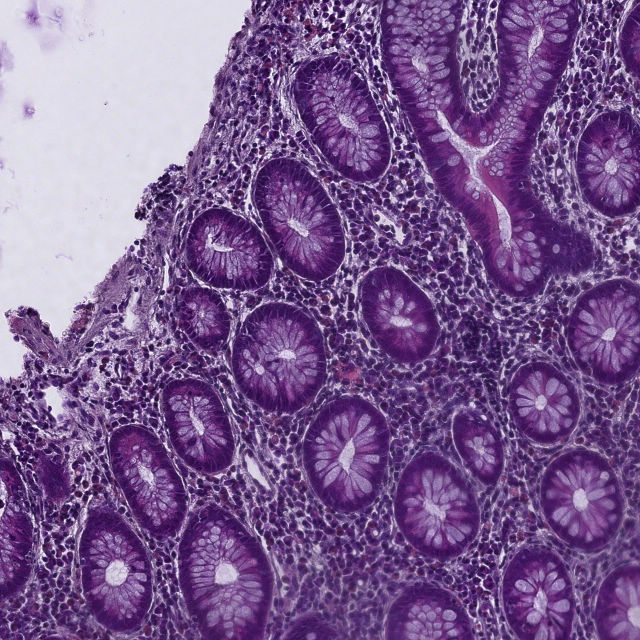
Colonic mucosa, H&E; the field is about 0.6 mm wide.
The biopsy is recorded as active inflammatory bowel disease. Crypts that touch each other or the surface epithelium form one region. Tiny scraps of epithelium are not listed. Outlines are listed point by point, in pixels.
Epithelium:
309,61 297,73 291,92 313,141 345,177 360,183 378,178 389,164 392,147 370,90 339,57
382,0 382,65 436,187 463,216 489,278 521,300 552,277 586,272 595,256 591,238 553,218 531,176 537,133 572,56 580,0 500,0 499,86 481,113 469,108 461,86 465,0
609,111 582,135 576,173 587,202 619,217 639,207 639,126 626,112
639,4 628,15 619,38 620,52 625,66 639,76
201,214 185,241 186,261 199,278 241,291 261,287 271,278 274,258 251,222 226,208
268,162 255,181 253,201 278,256 311,280 332,275 346,253 336,206 300,162 290,158
174,380 162,394 162,410 173,447 201,473 222,471 232,462 236,441 218,395 198,379
193,287 183,293 175,311 189,338 211,352 228,338 232,321 218,294 207,288
268,304 244,322 235,338 230,366 240,390 270,412 289,414 310,402 324,384 328,353 316,323 305,313 281,303
377,269 362,283 362,314 374,339 395,360 411,364 426,358 440,329 430,300 401,272
534,362 522,368 510,384 509,411 522,433 538,443 553,444 571,434 578,422 581,400 564,374 548,363
628,280 605,282 585,293 567,322 568,346 580,369 610,385 628,381 639,368 639,286
0,458 1,601 13,597 25,586 36,557 34,527 26,505 24,485 18,469 8,460
49,458 42,466 42,482 49,498 58,501 68,495 71,477 59,459
96,509 88,516 80,542 84,596 99,622 127,633 147,615 154,593 153,569 127,523 111,511
120,428 108,448 114,476 141,526 159,537 172,535 188,508 181,479 155,434 138,425
202,509 179,546 188,612 205,639 263,639 274,594 270,562 237,519 221,508
343,397 328,405 303,442 303,463 318,497 329,507 353,513 369,506 383,487 389,431 369,402
427,453 402,475 395,518 419,552 447,560 463,553 474,541 481,525 473,487 445,459
469,409 454,422 456,447 473,476 484,484 492,485 499,479 505,463 506,450 501,433 483,417 480,410
575,449 549,467 540,501 551,528 570,545 590,552 616,535 625,502 610,464 593,451
284,639 337,639 337,635 331,626 310,615 300,618
387,619 386,639 474,639 472,622 459,601 429,584 410,586 393,604
521,550 507,568 502,586 510,626 520,639 569,639 577,602 567,567 542,547
639,565 617,569 601,587 594,612 600,639 639,639
Epithelium makes up about 45% of the tissue, in 25 regions, 10 cut by the border.